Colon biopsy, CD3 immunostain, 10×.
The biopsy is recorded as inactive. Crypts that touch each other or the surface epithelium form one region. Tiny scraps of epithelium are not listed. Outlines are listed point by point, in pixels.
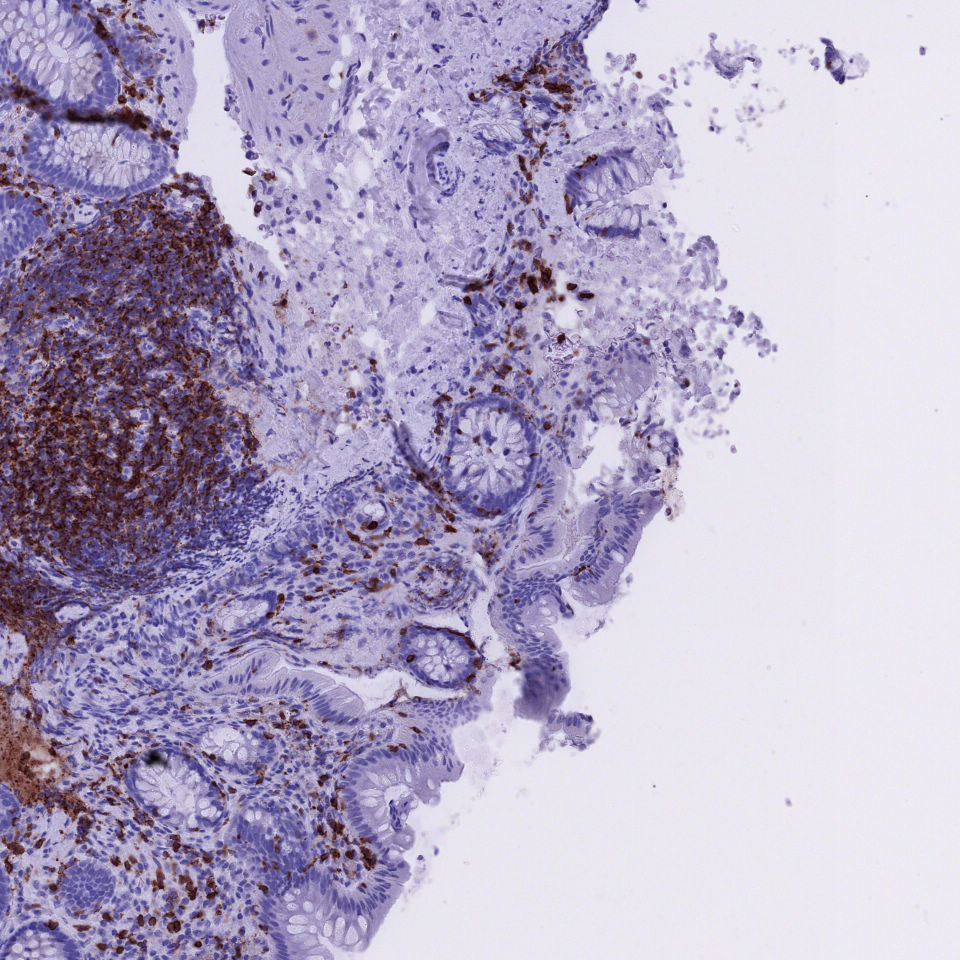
Epithelium makes up about 25% of the tissue, in 17 regions, 6 cut by the border.
Epithelium:
(0, 0) (0, 75) (20, 83) (43, 106) (21, 140) (28, 173) (102, 200) (127, 199) (161, 184) (170, 155) (115, 109) (116, 68) (154, 77) (162, 65) (156, 49) (88, 17) (75, 0)
(547, 98) (484, 89) (471, 115) (470, 146) (481, 157) (506, 158) (530, 144) (557, 116)
(35, 196) (15, 191) (0, 194) (0, 270) (34, 245) (52, 225) (45, 204)
(652, 140) (615, 147) (567, 174) (563, 201) (578, 227) (606, 239) (636, 239) (656, 225) (649, 205) (632, 200) (635, 192) (653, 184) (659, 167)
(470, 293) (465, 296) (464, 303) (470, 315) (468, 334) (475, 339) (491, 332) (498, 324) (499, 315) (496, 306) (488, 297)
(643, 351) (633, 348) (622, 351) (614, 358) (614, 364) (602, 385) (583, 395) (580, 404) (593, 423) (607, 424) (621, 417) (651, 387) (655, 366)
(365, 493) (355, 503) (353, 511) (355, 520) (364, 529) (376, 531) (388, 524) (391, 517) (391, 508) (386, 499) (380, 494)
(465, 402) (451, 418) (441, 459) (453, 502) (477, 519) (505, 515) (525, 497) (531, 502) (519, 547) (499, 572) (487, 608) (502, 649) (521, 665) (517, 714) (553, 733) (589, 739) (593, 717) (560, 709) (570, 688) (569, 663) (554, 627) (570, 619) (576, 605) (603, 605) (618, 595) (644, 529) (665, 501) (659, 489) (640, 487) (678, 457) (677, 436) (650, 418) (638, 424) (627, 443) (630, 477) (617, 469) (600, 482) (569, 532) (568, 476) (557, 444) (547, 438) (539, 447) (525, 409) (490, 395)
(276, 592) (265, 590) (227, 600) (204, 617) (201, 625) (209, 634) (228, 636) (266, 624) (274, 613)
(467, 633) (422, 620) (400, 632) (394, 662) (424, 687) (457, 696) (400, 700) (394, 742) (354, 758) (338, 781) (339, 806) (367, 866) (355, 888) (344, 888) (317, 864) (305, 821) (290, 808) (259, 799) (232, 813) (230, 841) (258, 889) (258, 927) (271, 945) (267, 959) (336, 959) (337, 950) (366, 950) (411, 878) (404, 855) (416, 843) (410, 815) (439, 800) (443, 783) (460, 779) (465, 764) (454, 731) (493, 709) (496, 669) (483, 666)
(132, 761) (127, 788) (159, 822) (187, 833) (220, 827) (228, 811) (223, 790) (187, 750) (158, 747)
(190, 738) (205, 757) (235, 775) (263, 772) (280, 754) (272, 736) (233, 721) (212, 721) (196, 729)
(194, 686) (206, 695) (292, 700) (315, 720) (336, 731) (370, 725) (378, 717) (345, 684) (314, 669) (287, 666) (281, 654) (270, 646) (250, 652)
(0, 865) (0, 923) (6, 914) (11, 900) (10, 882)
(0, 786) (0, 837) (16, 824) (20, 812) (16, 796)
(109, 869) (91, 861) (73, 863) (61, 874) (57, 896) (68, 913) (92, 914) (112, 901) (116, 878)
(0, 959) (84, 959) (74, 937) (57, 922) (43, 919) (25, 923) (6, 940)